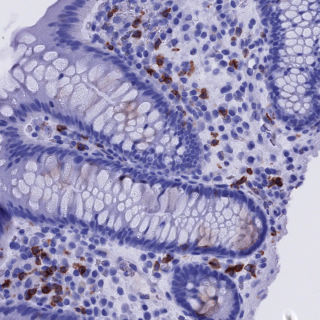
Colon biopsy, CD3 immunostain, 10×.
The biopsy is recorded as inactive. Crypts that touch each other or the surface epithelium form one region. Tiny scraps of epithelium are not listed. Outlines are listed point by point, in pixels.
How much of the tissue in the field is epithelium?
About 50%.
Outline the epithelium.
15,34 13,50 24,51 9,71 14,88 0,93 0,263 17,221 76,226 144,251 245,258 258,250 267,217 240,191 159,177 25,135 30,119 47,115 151,168 191,174 207,161 195,126 84,37 102,0 58,0
256,0 270,35 270,105 286,125 307,128 319,120 319,0
0,303 0,319 81,319 69,311 48,311 26,304
176,270 171,281 171,296 194,319 237,319 242,297 232,280 213,267 198,263